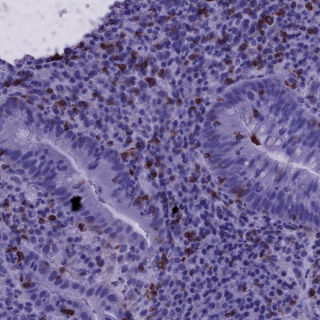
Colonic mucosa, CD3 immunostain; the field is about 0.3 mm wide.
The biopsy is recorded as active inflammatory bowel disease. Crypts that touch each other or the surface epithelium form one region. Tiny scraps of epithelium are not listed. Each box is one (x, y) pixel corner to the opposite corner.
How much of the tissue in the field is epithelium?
About 30%.
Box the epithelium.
(0, 97) to (167, 257)
(201, 77) to (319, 229)
(18, 246) to (124, 319)